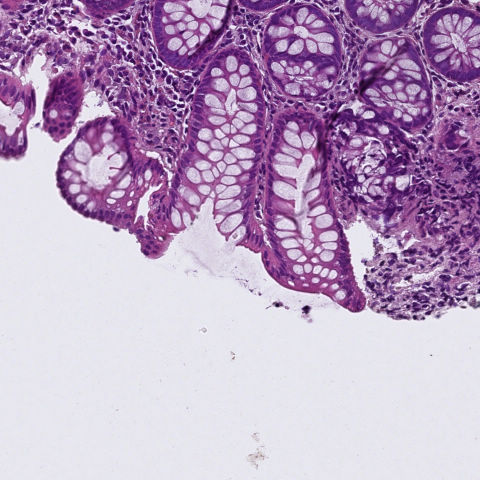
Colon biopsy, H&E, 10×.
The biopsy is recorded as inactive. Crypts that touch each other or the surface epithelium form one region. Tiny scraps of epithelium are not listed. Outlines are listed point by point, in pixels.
Epithelium:
0,72 0,101 19,120 12,132 0,123 0,156 14,159 28,148 27,126 36,113 37,96 32,85
73,72 66,72 52,80 41,111 42,129 54,139 65,138 72,131 83,105 86,91 82,81
434,94 411,40 373,41 360,59 356,95 324,122 304,110 283,112 265,153 262,79 252,58 230,47 201,79 171,177 123,120 107,115 79,130 59,159 56,181 74,210 127,230 152,259 210,201 219,233 259,254 275,282 356,313 366,300 329,166 360,212 392,218 409,211 426,193 409,134 433,118; excluding 262,159 265,160 265,172 266,173 265,199 264,200 264,223 263,224 261,224 255,218 256,190 258,182 259,167; excluding 310,155 314,163 309,169 305,179 303,189 301,192 301,209 297,212 295,210 296,206 295,198 291,195 286,196 280,193 277,187 279,184 283,184 293,190 296,190 298,188 299,182 295,177 285,175 284,173 280,172 277,169 277,167 290,166 297,169 303,163 304,158 307,155; excluding 110,148 115,155 121,157 122,164 115,174 108,176 108,182 106,184 97,184 89,178 89,163 93,157 102,155 105,148
79,0 86,10 96,17 119,12 135,0
156,48 169,66 183,71 195,68 228,28 238,5 266,12 288,0 156,0 152,12
296,3 269,19 262,36 263,59 269,77 285,96 312,103 330,91 341,74 342,40 324,11
345,0 345,8 356,25 375,35 405,26 420,5 419,0
443,8 424,26 423,47 429,63 443,76 460,83 479,79 479,14 464,6
457,119 454,119 442,127 440,136 440,152 446,159 450,161 459,160 462,155 463,126 461,122
Epithelium makes up about 60% of the tissue, in 9 regions, 5 cut by the border.